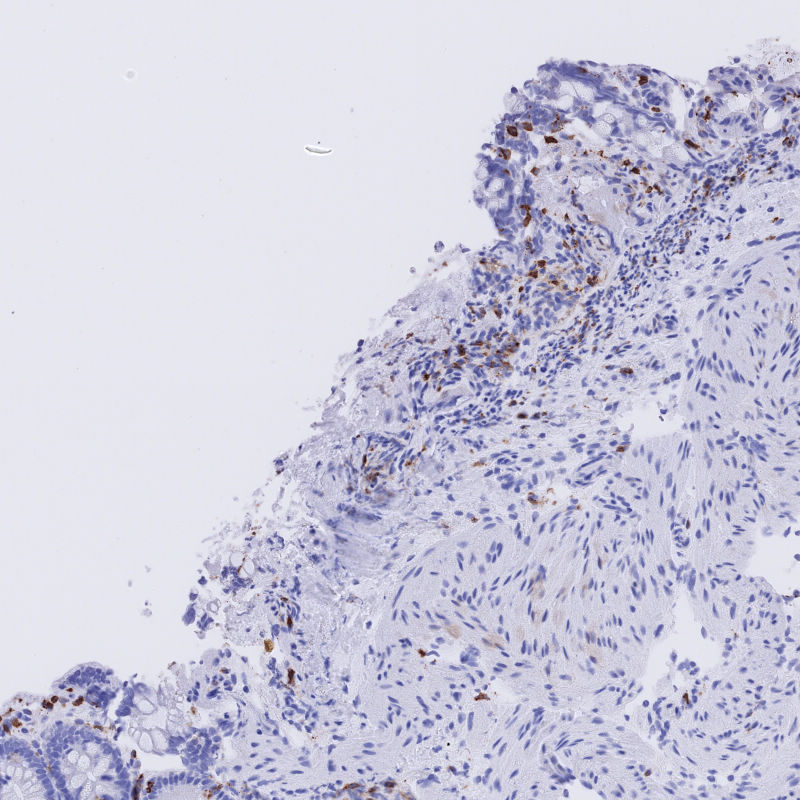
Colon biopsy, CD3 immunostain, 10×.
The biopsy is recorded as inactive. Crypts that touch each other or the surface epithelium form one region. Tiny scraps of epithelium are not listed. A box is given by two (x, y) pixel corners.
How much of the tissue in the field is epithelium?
About 10%.
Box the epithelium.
(503, 57)-(680, 161)
(703, 63)-(799, 140)
(473, 153)-(521, 252)
(566, 160)-(657, 255)
(0, 723)-(132, 799)
(113, 681)-(236, 799)